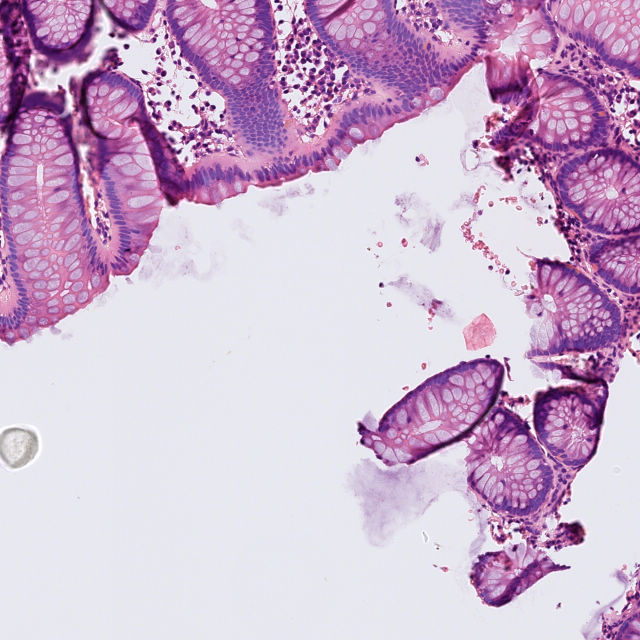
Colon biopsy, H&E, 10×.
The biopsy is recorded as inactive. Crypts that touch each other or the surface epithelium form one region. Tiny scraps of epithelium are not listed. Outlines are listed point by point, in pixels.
Epithelium makes up about 65% of the tissue, in 6 regions, 2 cut by the border.
Epithelium:
0,4 0,125 10,126 0,161 0,226 9,298 0,294 1,341 26,340 87,305 111,276 131,274 164,204 211,206 250,185 275,187 335,170 358,145 444,101 478,64 485,67 491,97 516,111 494,140 583,152 559,169 553,189 586,228 604,236 589,249 596,273 625,294 639,294 639,161 618,146 603,146 611,120 589,85 530,65 554,59 569,38 639,80 639,0 434,0 453,30 449,43 419,34 399,14 397,0 303,0 321,41 383,94 346,108 313,142 296,133 278,89 270,0 213,0 214,8 201,0 166,0 169,30 182,56 224,100 244,157 185,167 169,153 139,87 105,67 88,73 77,101 111,222 108,248 92,225 63,97 28,84 29,44 46,59 69,63 89,49 101,13 133,35 148,27 158,0; excluding 524,29 527,32 527,34 523,38 523,42 519,46 519,50 514,57 509,59 498,51 500,44 503,40 508,37 514,36 518,30
360,428 364,446 391,467 464,442 470,487 495,511 512,517 539,510 554,485 528,425 501,401 505,370 491,358 463,361 427,379 376,425
537,259 536,285 525,304 528,310 536,310 546,330 531,336 525,356 543,371 565,375 568,367 550,357 604,349 619,341 627,329 618,306 585,274 566,262
605,387 600,391 582,386 557,387 536,398 534,428 552,455 570,467 586,465 597,453 608,399
564,567 548,556 540,556 529,549 521,551 513,546 483,554 474,564 471,577 482,600 489,606 499,608 546,575 562,571
639,610 631,613 626,618 613,639 639,639